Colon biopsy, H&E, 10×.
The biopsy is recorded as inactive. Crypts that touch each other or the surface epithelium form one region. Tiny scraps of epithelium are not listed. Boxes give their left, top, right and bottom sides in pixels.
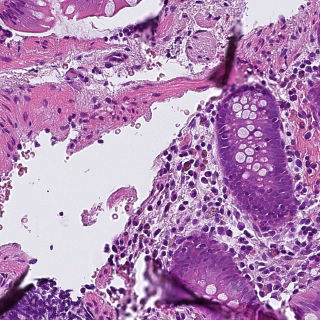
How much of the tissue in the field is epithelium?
About 20%.
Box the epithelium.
left=0, top=0, right=144, bottom=34
left=215, top=83, right=298, bottom=231
left=167, top=233, right=288, bottom=319
left=289, top=282, right=319, bottom=319